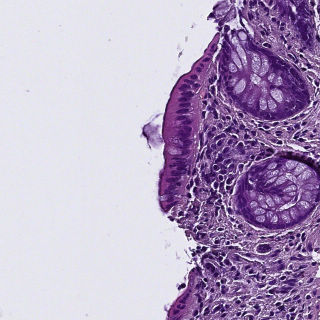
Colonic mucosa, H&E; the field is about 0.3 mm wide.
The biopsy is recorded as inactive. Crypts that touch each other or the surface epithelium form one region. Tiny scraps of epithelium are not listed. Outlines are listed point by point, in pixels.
Epithelium:
(209, 54) (200, 58) (177, 81) (162, 117) (163, 167) (159, 173) (158, 199) (162, 210) (168, 214) (176, 214) (186, 196) (201, 121) (202, 91) (213, 64)
(222, 22) (218, 75) (228, 98) (243, 112) (265, 121) (280, 121) (301, 112) (311, 99) (304, 77) (248, 30)
(265, 0) (279, 18) (297, 33) (304, 46) (314, 46) (317, 28) (308, 0)
(302, 153) (282, 151) (244, 175) (234, 203) (246, 221) (275, 232) (293, 229) (309, 219) (319, 206) (319, 165)
(196, 269) (194, 268) (189, 273) (187, 287) (167, 310) (166, 319) (184, 319) (189, 315) (194, 301)
Epithelium makes up about 40% of the tissue, in 5 regions, 3 cut by the border.